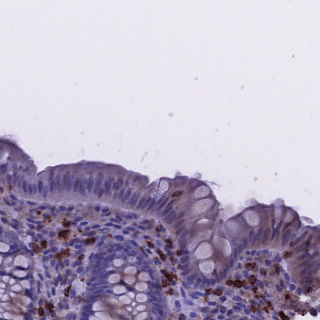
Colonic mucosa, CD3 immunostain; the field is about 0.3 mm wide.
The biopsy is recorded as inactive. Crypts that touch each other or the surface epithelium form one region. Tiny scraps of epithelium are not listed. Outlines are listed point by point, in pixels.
Epithelium:
(0, 224) (0, 319) (33, 319) (38, 295) (35, 264) (23, 241)
(0, 136) (0, 185) (38, 201) (109, 203) (163, 222) (177, 242) (182, 278) (197, 289) (224, 282) (247, 250) (281, 249) (300, 290) (319, 311) (319, 227) (304, 223) (288, 206) (255, 204) (232, 213) (206, 181) (187, 176) (152, 180) (99, 161) (40, 170) (14, 141)
(99, 249) (89, 265) (79, 319) (167, 319) (164, 289) (147, 255) (127, 242) (112, 242)
Epithelium makes up about 55% of the tissue, in 3 regions, 3 cut by the border.